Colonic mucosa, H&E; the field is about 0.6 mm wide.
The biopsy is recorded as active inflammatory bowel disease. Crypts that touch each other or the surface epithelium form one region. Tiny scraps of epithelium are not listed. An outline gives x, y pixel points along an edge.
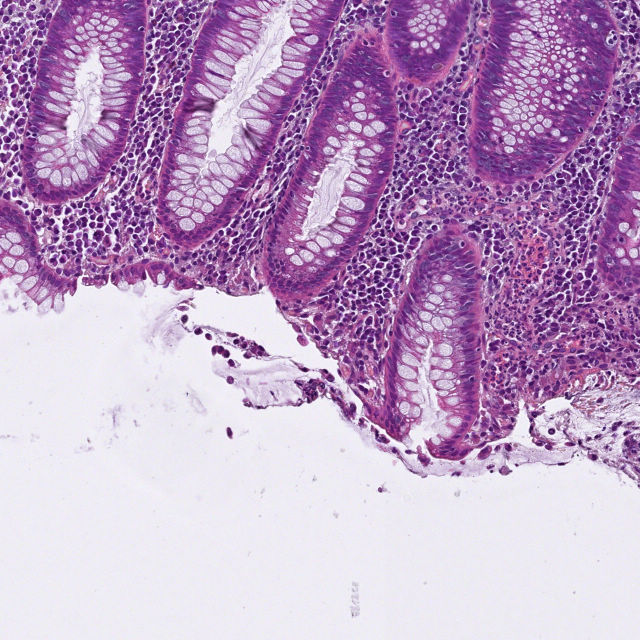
Epithelium:
147,0 63,0 53,18 21,156 24,182 39,201 87,194 122,155 143,88; excluding 97,47 99,62 103,69 100,87 100,115 97,121 80,138 79,145 71,148 66,122 73,110 72,102 78,96 75,83 76,72 80,65 87,61 93,49
346,0 294,2 293,34 282,47 281,64 241,105 248,113 245,122 239,124 217,169 204,173 201,163 208,153 211,120 217,103 230,91 235,65 258,47 265,19 286,0 215,3 195,44 160,175 157,214 174,242 198,245 231,220 272,154
473,0 390,0 390,58 359,40 339,62 265,234 261,274 277,298 314,295 354,254 393,167 391,67 420,83 436,78 455,57; excluding 350,158 353,162 344,180 343,190 339,197 335,214 326,225 321,225 316,230 306,233 305,223 308,219 311,199 319,194 321,176 332,170 341,158
604,0 490,0 469,142 487,181 507,185 548,169 596,119 618,54
639,123 623,141 615,161 597,267 606,285 624,293 639,288
0,200 0,284 5,278 20,276 16,283 18,288 40,306 49,302 54,307 66,293 73,296 77,284 60,276 46,263 38,239 22,212
451,227 416,260 390,337 384,401 367,402 365,411 394,439 408,437 424,417 415,397 426,362 447,432 425,444 434,457 456,461 470,453 466,437 480,406 483,272 472,242
194,286 194,283 188,277 178,273 170,265 159,261 144,261 126,265 116,270 110,276 101,274 92,277 87,276 82,280 83,285 97,288 104,286 108,282 118,288 121,286 137,286 144,284 147,278 150,279 154,286 161,285 163,288 171,286 177,291 188,290
Epithelium makes up about 45% of the tissue, in 8 regions, 6 cut by the border.